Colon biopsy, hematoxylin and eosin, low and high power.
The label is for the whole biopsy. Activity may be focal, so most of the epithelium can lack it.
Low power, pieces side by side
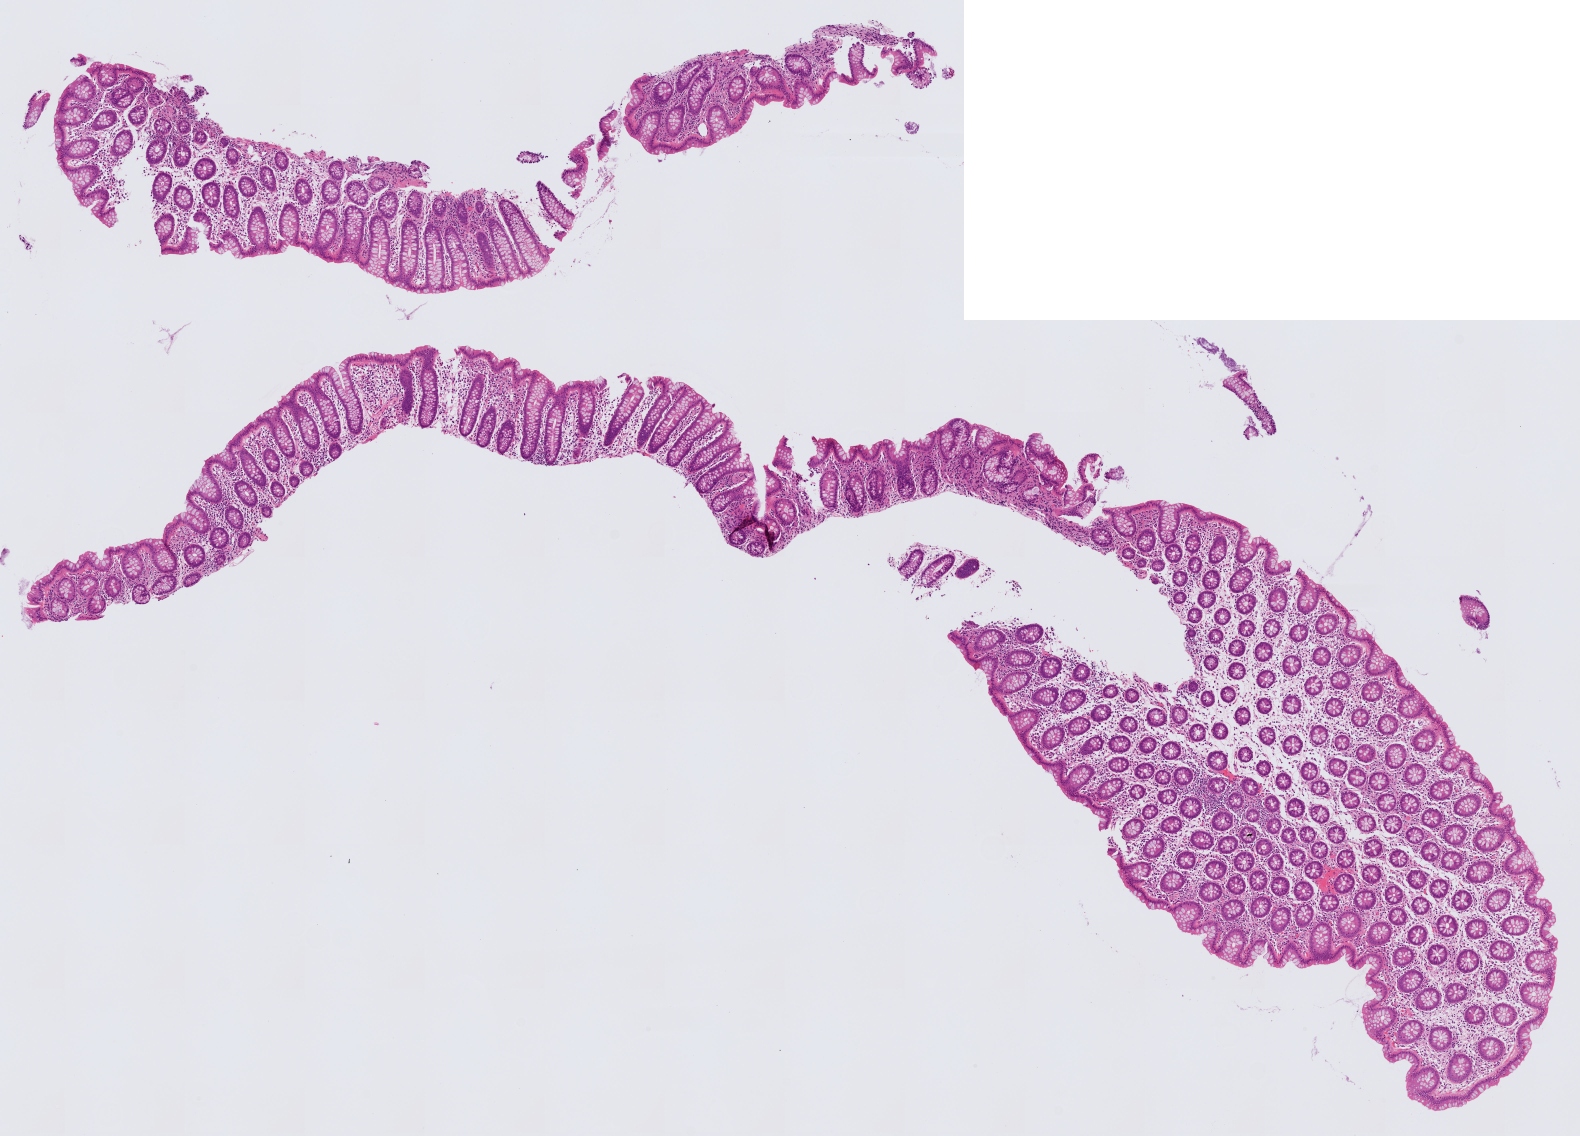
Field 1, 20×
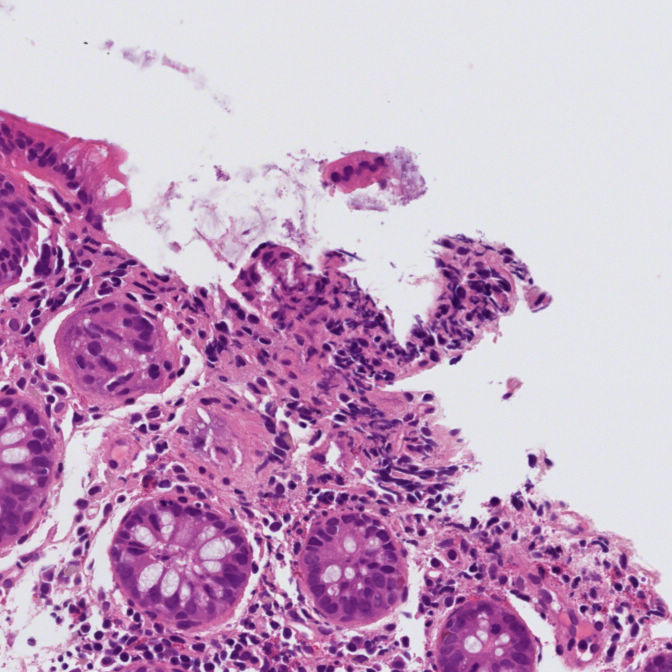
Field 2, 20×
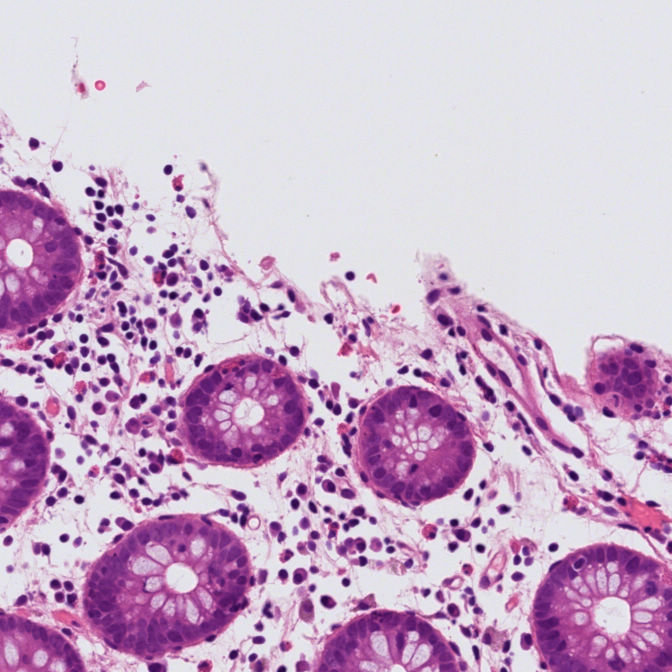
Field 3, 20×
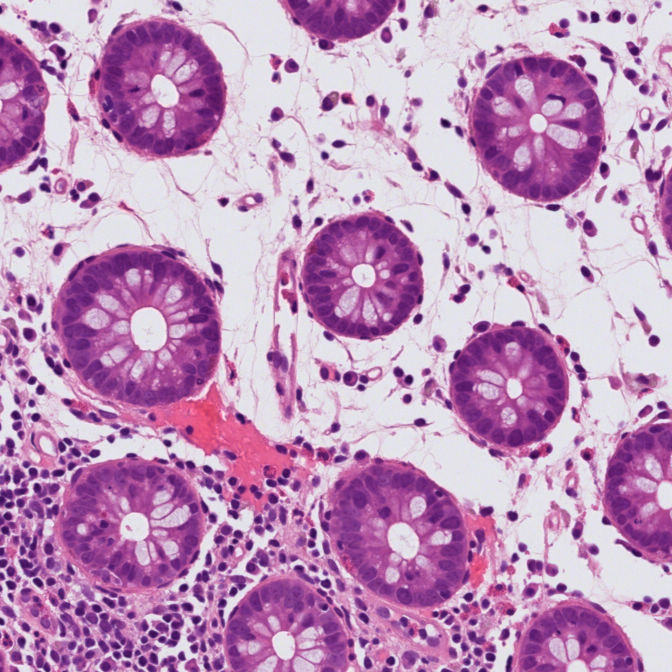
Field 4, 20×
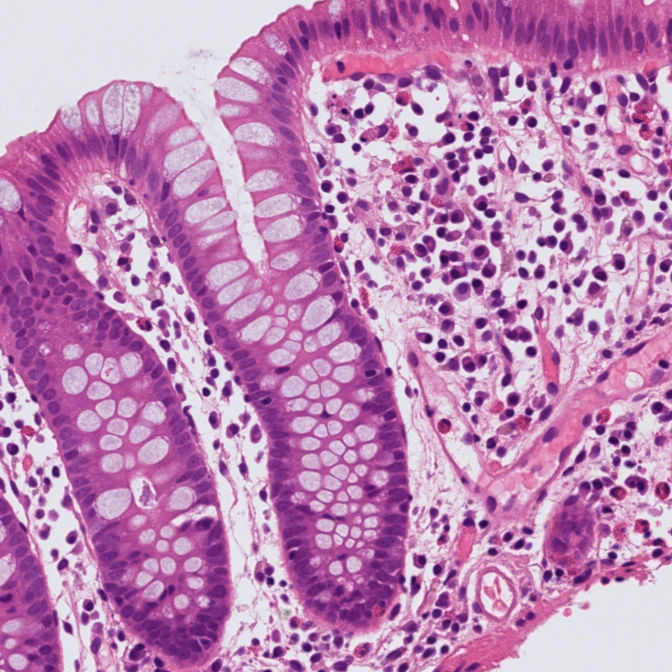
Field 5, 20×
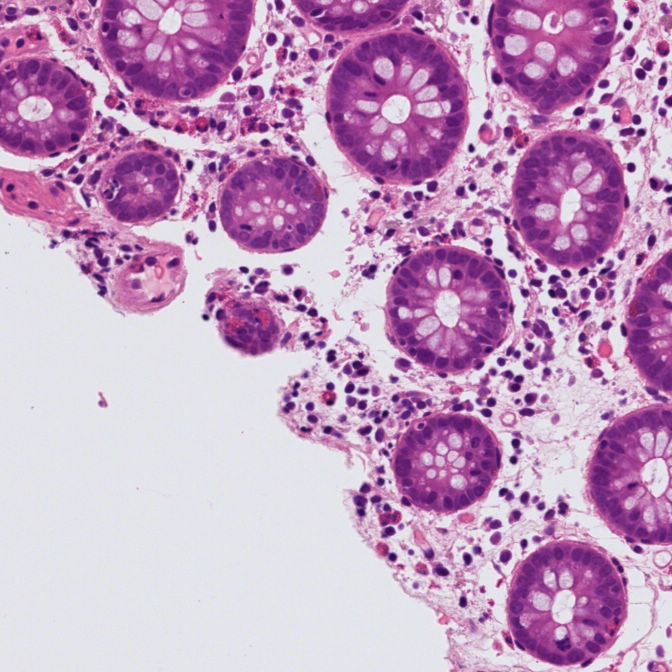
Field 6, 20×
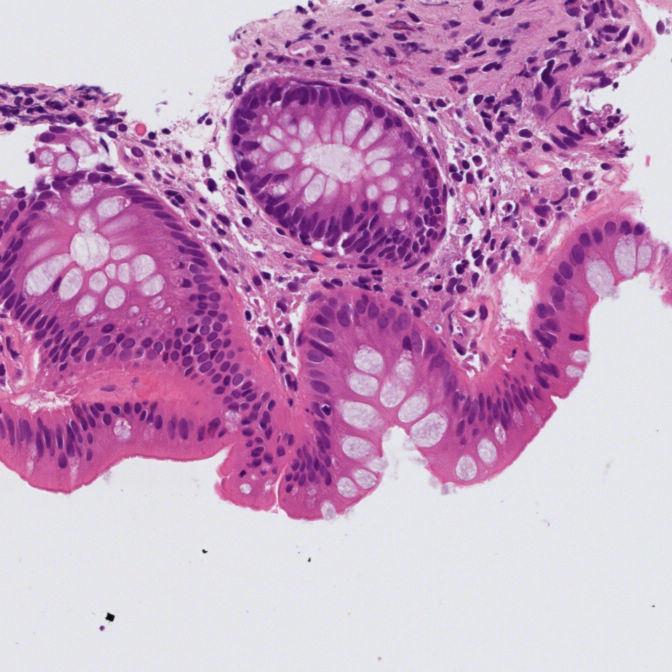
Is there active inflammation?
Inactive: the epithelium is free of neutrophils.